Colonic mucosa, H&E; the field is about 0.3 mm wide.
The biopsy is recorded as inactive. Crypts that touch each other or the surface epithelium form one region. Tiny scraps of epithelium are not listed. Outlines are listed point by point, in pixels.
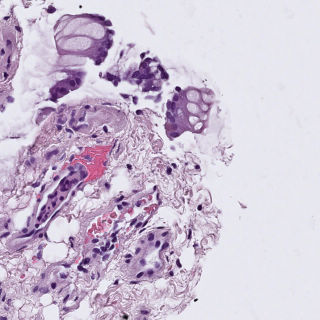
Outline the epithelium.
105,17 84,12 64,13 56,19 52,28 57,53 53,66 55,81 49,90 52,101 57,101 82,85 87,74 84,68 87,59 95,66 104,62 114,42 111,23
98,74 101,78 111,82 115,87 121,81 126,81 130,85 135,86 137,92 144,94 150,100 161,98 163,85 170,84 170,75 167,67 156,55 150,57 148,55 149,50 139,54 140,61 138,64 134,63 126,66 125,62 129,58 129,47 126,50 122,49 118,57 113,59 113,63
210,91 189,86 174,93 166,105 165,129 169,137 175,139 185,132 197,134 206,128 213,106
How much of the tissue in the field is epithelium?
About 15%.